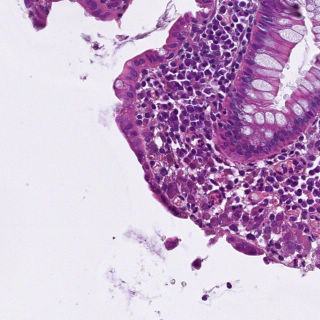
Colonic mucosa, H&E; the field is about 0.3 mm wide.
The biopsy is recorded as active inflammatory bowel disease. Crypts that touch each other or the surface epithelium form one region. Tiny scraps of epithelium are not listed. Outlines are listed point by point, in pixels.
Epithelium:
32,26 38,31 45,27 52,3 64,0 24,0 23,2
69,0 71,2 77,2 90,16 103,22 115,21 122,16 121,12 113,9 100,0
216,0 194,0 200,9 194,15 190,11 185,13 172,26 161,47 149,49 127,61 113,85 113,90 119,100 115,108 116,123 141,165 147,186 169,213 183,219 189,218 190,213 172,203 158,184 153,169 146,159 137,112 141,79 151,69 178,53 185,44 192,25 202,25 212,16
319,0 260,1 253,37 216,130 216,145 231,160 254,162 272,155 319,114 319,53 280,109 274,99 290,52 307,33 306,17 319,48
226,237 228,243 237,251 246,255 260,255 267,252 264,247 252,244 233,234
Epithelium makes up about 35% of the tissue, in 5 regions, 4 cut by the border.